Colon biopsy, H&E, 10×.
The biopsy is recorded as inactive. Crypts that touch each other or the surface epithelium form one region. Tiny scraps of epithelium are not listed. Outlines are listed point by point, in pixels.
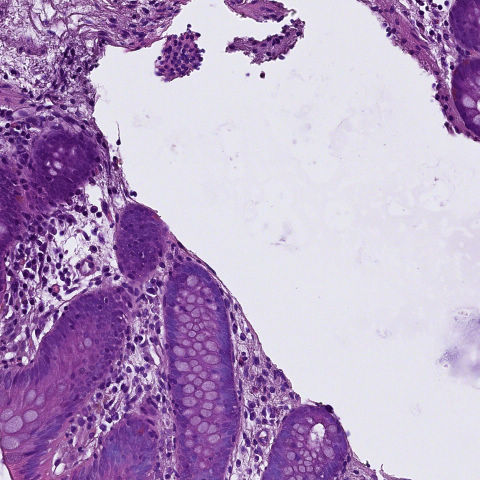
Epithelium:
(457, 0) (450, 12) (453, 36) (465, 47) (479, 52) (479, 0)
(479, 58) (469, 59) (461, 63) (452, 76) (452, 99) (455, 109) (471, 136) (478, 140)
(82, 132) (60, 130) (46, 135) (34, 148) (29, 182) (23, 191) (16, 171) (0, 163) (0, 317) (7, 255) (23, 229) (24, 215) (50, 210) (96, 173) (100, 152)
(136, 203) (129, 204) (118, 219) (114, 240) (120, 270) (126, 277) (139, 283) (155, 270) (164, 254) (168, 231) (156, 212)
(132, 287) (108, 285) (80, 294) (32, 360) (18, 365) (0, 360) (0, 448) (11, 479) (152, 479) (159, 435) (139, 416) (116, 425) (78, 465) (60, 473) (55, 468) (71, 419) (121, 354)
(185, 262) (163, 297) (176, 479) (225, 479) (242, 427) (230, 305) (204, 268)
(329, 406) (303, 405) (284, 419) (261, 479) (334, 479) (341, 472) (350, 445)
Epithelium makes up about 40% of the tissue, in 7 regions, 6 cut by the border.